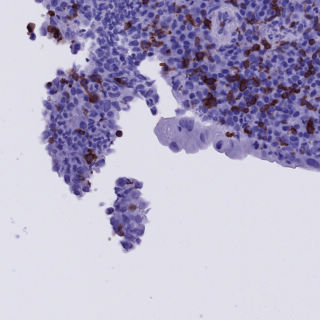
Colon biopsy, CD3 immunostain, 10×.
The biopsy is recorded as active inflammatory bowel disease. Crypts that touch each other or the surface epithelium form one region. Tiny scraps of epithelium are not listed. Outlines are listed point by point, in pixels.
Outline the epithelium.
154,126 154,133 162,145 176,153 193,155 211,147 230,160 241,161 250,156 293,169 319,172 319,158 272,147 192,116 162,117
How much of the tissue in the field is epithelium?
About 10%.